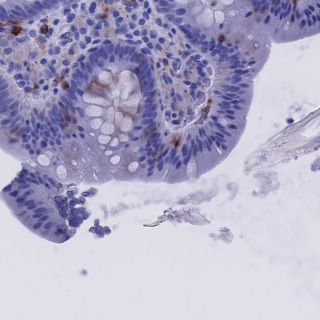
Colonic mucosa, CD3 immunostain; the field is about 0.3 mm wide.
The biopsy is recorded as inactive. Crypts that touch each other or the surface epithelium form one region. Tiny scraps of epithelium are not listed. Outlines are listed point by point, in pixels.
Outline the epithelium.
(319, 0) (153, 0) (213, 72) (208, 107) (180, 132) (165, 127) (152, 61) (122, 41) (94, 48) (59, 94) (42, 102) (26, 99) (0, 70) (0, 149) (20, 162) (2, 191) (31, 232) (60, 243) (71, 233) (52, 199) (68, 186) (179, 184) (206, 174) (239, 142) (271, 45) (319, 34)
(0, 26) (21, 24) (79, 0) (0, 0)
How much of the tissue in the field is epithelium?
About 60%.